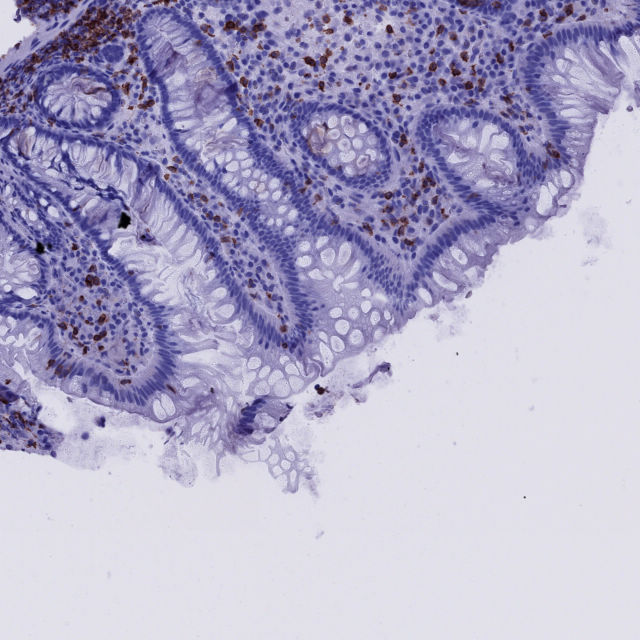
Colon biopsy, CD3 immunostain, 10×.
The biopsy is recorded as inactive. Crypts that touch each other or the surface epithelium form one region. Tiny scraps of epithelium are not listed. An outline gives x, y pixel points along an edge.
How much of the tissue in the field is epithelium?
About 60%.
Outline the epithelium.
(639, 0) (621, 0) (616, 19) (547, 34) (520, 61) (544, 145) (528, 145) (484, 108) (442, 105) (417, 118) (418, 145) (465, 213) (410, 264) (315, 201) (262, 140) (221, 54) (172, 7) (146, 11) (136, 41) (169, 139) (268, 253) (289, 321) (251, 301) (219, 241) (157, 166) (124, 145) (1, 117) (0, 149) (22, 176) (0, 179) (0, 203) (58, 256) (67, 242) (57, 223) (70, 216) (145, 310) (153, 355) (135, 378) (117, 379) (73, 354) (50, 319) (23, 310) (46, 292) (50, 266) (0, 211) (0, 405) (33, 423) (43, 408) (37, 391) (46, 386) (164, 426) (219, 461) (267, 446) (271, 471) (296, 466) (295, 451) (280, 441) (295, 396) (422, 311) (477, 286) (502, 247) (568, 209) (601, 119) (624, 95) (639, 105)
(36, 82) (34, 103) (44, 117) (60, 126) (100, 130) (111, 123) (121, 108) (121, 94) (116, 85) (91, 67) (60, 65)
(93, 57) (99, 64) (117, 62) (123, 57) (124, 48) (119, 44) (106, 44)
(293, 104) (290, 131) (301, 150) (328, 174) (359, 191) (383, 191) (390, 185) (396, 164) (376, 124) (337, 103)
(443, 0) (486, 17) (507, 15) (516, 7) (517, 0)